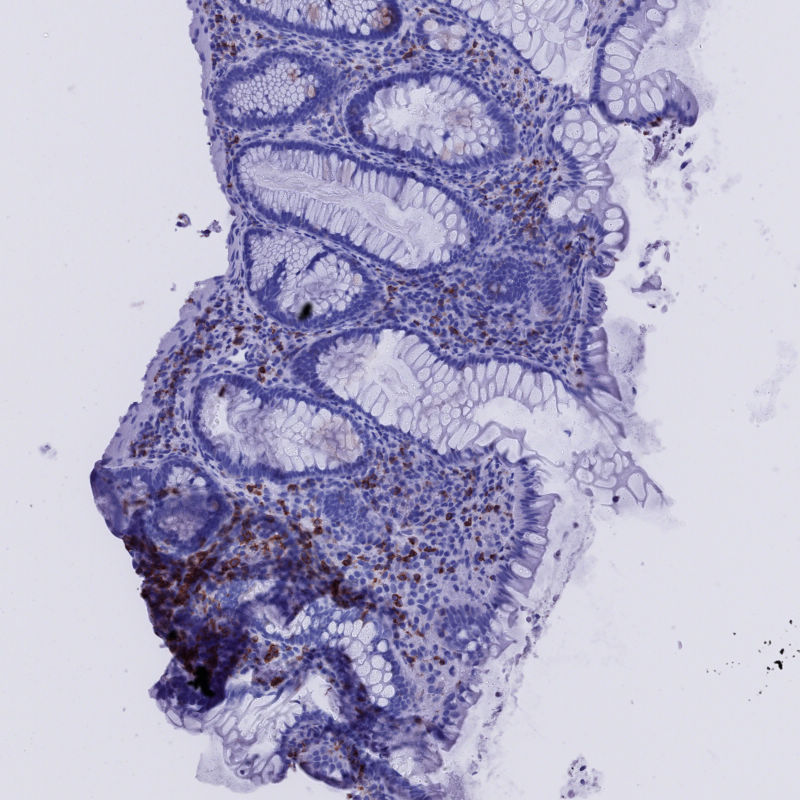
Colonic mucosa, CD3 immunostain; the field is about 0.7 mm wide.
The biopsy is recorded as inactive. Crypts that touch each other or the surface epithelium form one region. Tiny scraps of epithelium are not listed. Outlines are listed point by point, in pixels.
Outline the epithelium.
681,0 632,0 595,50 587,91 558,109 545,134 560,176 537,205 537,220 552,239 587,234 594,240 583,268 576,382 519,356 456,358 423,330 391,321 345,329 303,350 290,369 311,395 264,387 232,372 204,377 194,389 191,431 237,481 288,483 367,467 374,444 348,409 447,465 493,457 515,480 516,526 488,597 441,608 433,622 461,671 432,719 381,612 346,608 322,591 291,585 280,563 247,564 228,577 215,596 227,614 265,640 312,646 336,673 319,672 303,657 285,674 262,671 229,687 198,688 181,673 154,685 151,697 168,722 215,737 237,779 255,788 281,784 290,771 293,735 325,724 356,743 375,777 398,798 467,799 462,780 446,771 446,757 462,742 493,664 519,652 524,605 545,566 557,495 546,489 548,459 529,444 525,430 481,422 480,408 499,398 532,412 573,405 601,439 572,455 570,478 607,493 614,507 651,502 657,485 623,447 639,438 638,389 620,378 605,326 603,281 629,246 632,227 613,195 617,177 610,159 619,139 610,130 645,131 667,122 691,128 701,118 703,105 672,70 651,69 651,42; excluding 375,353 378,351 390,351 393,358 399,361 408,370 413,384 408,385 403,380 399,372 393,367 389,367 377,379 369,379 368,365
338,73 303,52 269,51 218,81 213,109 224,129 296,125 333,101
227,0 253,23 339,42 384,40 403,22 396,0
345,112 349,132 364,147 452,172 501,167 518,152 511,116 475,82 449,69 403,71 379,79 357,94
417,23 417,40 434,56 455,57 468,46 470,36 466,28 455,20 428,14
419,0 466,19 542,76 556,60 568,65 597,18 583,0
230,163 237,191 266,219 318,235 404,277 469,263 495,229 437,180 312,141 254,141
244,234 245,288 269,317 287,327 328,329 368,313 378,299 379,287 368,271 321,241 262,226
484,266 482,290 493,303 534,303 539,314 548,318 565,313 567,285 554,266 510,256 490,260
96,467 90,487 108,529 117,538 132,536 151,544 162,557 201,550 231,514 216,478 188,457 171,457 155,467
328,492 323,499 323,512 328,520 346,527 357,538 364,540 373,528 368,509 349,491
301,764 309,777 332,788 349,789 357,783 354,767 345,757 328,747 314,750
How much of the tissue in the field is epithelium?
About 55%.